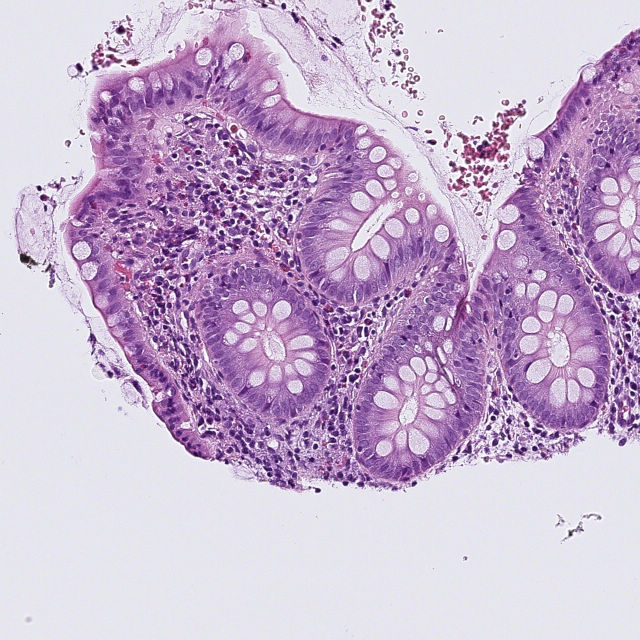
Colon biopsy, H&E, 10×.
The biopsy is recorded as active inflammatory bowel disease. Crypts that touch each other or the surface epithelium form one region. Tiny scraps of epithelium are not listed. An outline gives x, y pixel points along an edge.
Epithelium makes up about 50% of the tissue, in 2 regions, 1 cut by the border.
Epithelium:
(639, 28) (581, 72) (555, 119) (534, 137) (542, 150) (526, 151) (518, 187) (501, 207) (517, 216) (499, 224) (472, 291) (454, 227) (429, 196) (407, 192) (403, 169) (392, 164) (396, 153) (365, 123) (296, 108) (268, 55) (250, 42) (216, 34) (153, 66) (104, 77) (88, 112) (97, 174) (69, 209) (65, 242) (171, 435) (193, 456) (215, 459) (114, 272) (103, 215) (143, 194) (149, 172) (134, 140) (140, 121) (200, 100) (277, 154) (323, 158) (320, 187) (296, 241) (309, 279) (327, 296) (356, 305) (405, 276) (426, 279) (388, 330) (357, 400) (354, 444) (370, 473) (408, 482) (472, 432) (486, 407) (492, 339) (508, 383) (535, 420) (565, 431) (595, 420) (609, 394) (608, 328) (544, 218) (542, 183) (578, 126) (588, 124) (593, 168) (579, 201) (586, 252) (613, 289) (639, 291) (639, 126) (603, 98) (607, 78) (639, 59); excluding (546, 293) (556, 296) (552, 318) (562, 322) (561, 331) (569, 346) (570, 358) (567, 364) (575, 372) (571, 378) (579, 390) (574, 400) (568, 396) (561, 401) (556, 399) (553, 386) (558, 377) (548, 373) (538, 381) (529, 378) (531, 368) (542, 358) (539, 350) (527, 353) (522, 348) (522, 341) (528, 335) (524, 322) (528, 318) (539, 317) (541, 298); excluding (394, 203) (395, 208) (393, 213) (383, 222) (380, 228) (361, 248) (354, 250) (352, 248) (352, 243) (368, 219) (381, 205)
(237, 262) (203, 290) (195, 317) (229, 389) (256, 412) (283, 422) (306, 411) (333, 371) (331, 346) (314, 311) (285, 279)